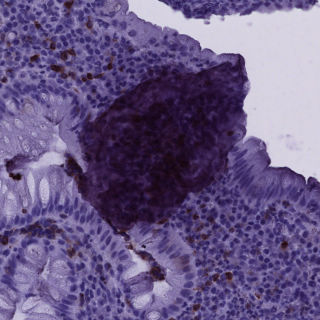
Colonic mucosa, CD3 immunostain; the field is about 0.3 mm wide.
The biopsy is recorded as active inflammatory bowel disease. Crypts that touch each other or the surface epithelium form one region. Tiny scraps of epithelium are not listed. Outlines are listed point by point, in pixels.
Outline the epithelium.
(11, 85) (0, 94) (0, 230) (42, 215) (70, 219) (112, 263) (127, 313) (138, 319) (170, 319) (192, 300) (196, 287) (191, 258) (170, 223) (144, 219) (128, 232) (138, 250) (164, 268) (168, 288) (158, 295) (144, 273) (129, 275) (137, 264) (130, 249) (81, 198) (65, 169) (66, 153) (78, 159) (83, 171) (95, 156) (97, 136) (89, 107) (77, 94) (47, 80)
(87, 0) (112, 29) (162, 57) (223, 72) (235, 72) (243, 66) (242, 58) (236, 54) (217, 53) (186, 33) (140, 17) (130, 8) (128, 0)
(25, 240) (0, 277) (0, 319) (75, 319) (75, 264) (65, 250) (48, 239)
(233, 132) (225, 148) (229, 175) (238, 191) (252, 200) (294, 206) (319, 223) (319, 184) (274, 166) (264, 145) (244, 129)
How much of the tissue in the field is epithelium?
About 35%.